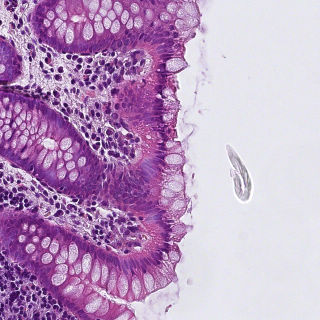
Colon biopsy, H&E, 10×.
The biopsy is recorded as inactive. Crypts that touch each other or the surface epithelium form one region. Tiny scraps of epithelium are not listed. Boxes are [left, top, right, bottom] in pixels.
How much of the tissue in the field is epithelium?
About 65%.
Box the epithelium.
[0, 0, 202, 319]